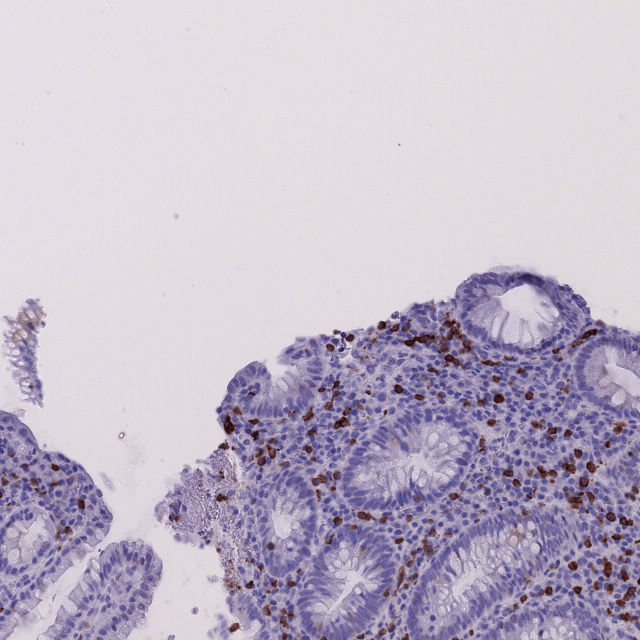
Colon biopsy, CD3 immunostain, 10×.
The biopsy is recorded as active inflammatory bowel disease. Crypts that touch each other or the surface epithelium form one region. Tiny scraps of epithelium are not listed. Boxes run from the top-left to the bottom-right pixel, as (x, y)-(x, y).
Epithelium:
(4, 298)-(46, 406)
(223, 336)-(327, 421)
(457, 268)-(580, 356)
(573, 333)-(639, 421)
(0, 509)-(164, 639)
(0, 506)-(59, 580)
(252, 468)-(319, 578)
(340, 407)-(477, 511)
(405, 507)-(586, 639)
(602, 439)-(639, 493)
(226, 592)-(275, 639)
(296, 524)-(397, 639)
(478, 602)-(603, 639)
Epithelium makes up about 45% of the tissue, in 13 regions, 8 cut by the border.